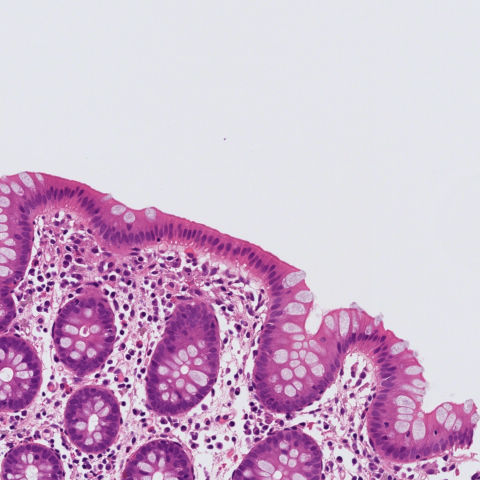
Colonic mucosa, H&E; the field is about 0.4 mm wide.
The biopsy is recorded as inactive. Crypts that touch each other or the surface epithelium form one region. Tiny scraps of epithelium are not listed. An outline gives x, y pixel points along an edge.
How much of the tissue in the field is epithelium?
About 55%.
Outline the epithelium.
0,176 0,333 16,311 13,292 30,258 35,219 50,210 67,210 113,254 135,254 166,244 217,261 256,282 266,308 253,385 267,407 292,411 312,404 346,358 355,354 377,375 368,431 381,453 397,461 420,461 473,444 479,414 471,398 443,401 425,411 429,383 417,352 383,320 368,320 367,311 355,302 325,310 316,331 309,331 306,323 316,304 306,274 271,251 153,205 133,208 76,179 29,170
0,337 0,411 19,411 36,399 43,383 43,367 29,342 19,337
98,293 68,303 58,313 52,331 60,360 80,375 98,370 112,353 117,338 114,314
203,301 182,303 176,308 151,359 145,391 150,409 160,415 178,418 210,393 217,381 222,356 220,327 214,311
1,466 1,479 64,479 64,469 56,453 37,443 24,443 14,448
88,386 69,400 64,425 71,441 82,451 98,454 115,442 122,415 111,392 100,386
121,478 194,479 195,469 180,442 156,440 142,446 129,459
323,454 307,434 295,429 278,431 244,457 231,479 321,479